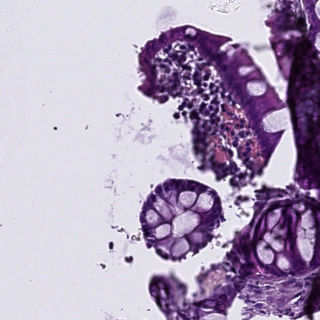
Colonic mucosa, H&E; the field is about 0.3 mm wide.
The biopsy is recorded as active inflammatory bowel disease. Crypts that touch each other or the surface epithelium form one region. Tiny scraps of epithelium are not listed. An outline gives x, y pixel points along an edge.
Epithelium makes up about 40% of the tissue, in 3 regions, 1 cut by the border.
Epithelium:
150,42 139,59 143,71 149,77 153,76 152,64 157,53 175,43 187,43 193,46 215,66 244,111 256,138 262,164 266,166 284,133 282,129 269,127 268,119 284,105 274,86 248,52 226,36 191,25 179,26 163,32
169,179 147,198 139,220 147,244 158,255 181,261 213,239 223,206 218,193 203,183
319,202 309,197 278,200 256,214 226,255 233,275 209,298 198,300 194,294 189,301 186,285 172,274 154,275 149,292 165,318 227,319 236,296 249,281 258,281 263,274 286,278 318,268